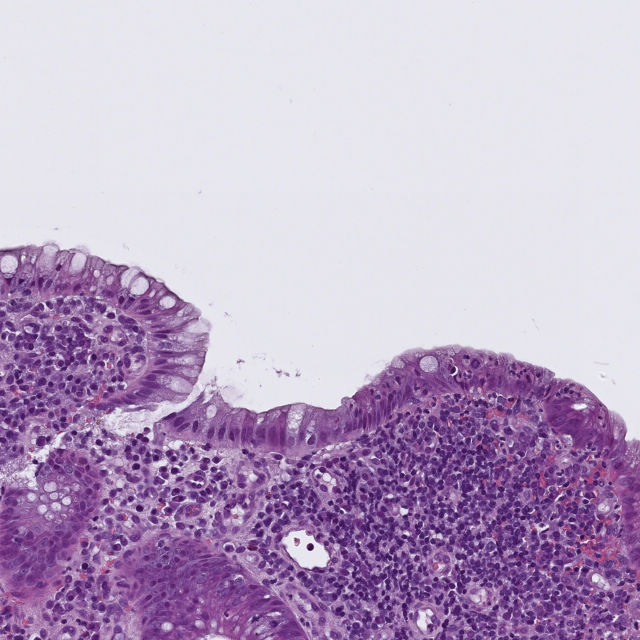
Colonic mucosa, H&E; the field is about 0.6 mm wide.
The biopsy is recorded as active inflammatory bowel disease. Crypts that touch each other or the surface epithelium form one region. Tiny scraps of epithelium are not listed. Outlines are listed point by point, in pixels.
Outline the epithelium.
0,249 0,301 96,297 139,320 148,331 148,364 123,393 97,410 106,416 150,412 163,403 187,401 155,425 175,440 221,451 299,454 371,431 428,396 485,392 539,400 558,436 593,452 607,467 621,504 621,541 639,570 639,442 627,439 621,418 580,384 508,354 440,347 397,357 335,409 304,403 262,412 234,407 203,393 193,395 206,361 208,335 200,311 138,268 75,250 50,252 46,245
76,450 58,448 30,477 2,484 0,574 14,597 33,605 56,584 102,498 103,473
117,562 139,639 309,639 285,602 200,541 150,540
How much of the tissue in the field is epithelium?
About 35%.